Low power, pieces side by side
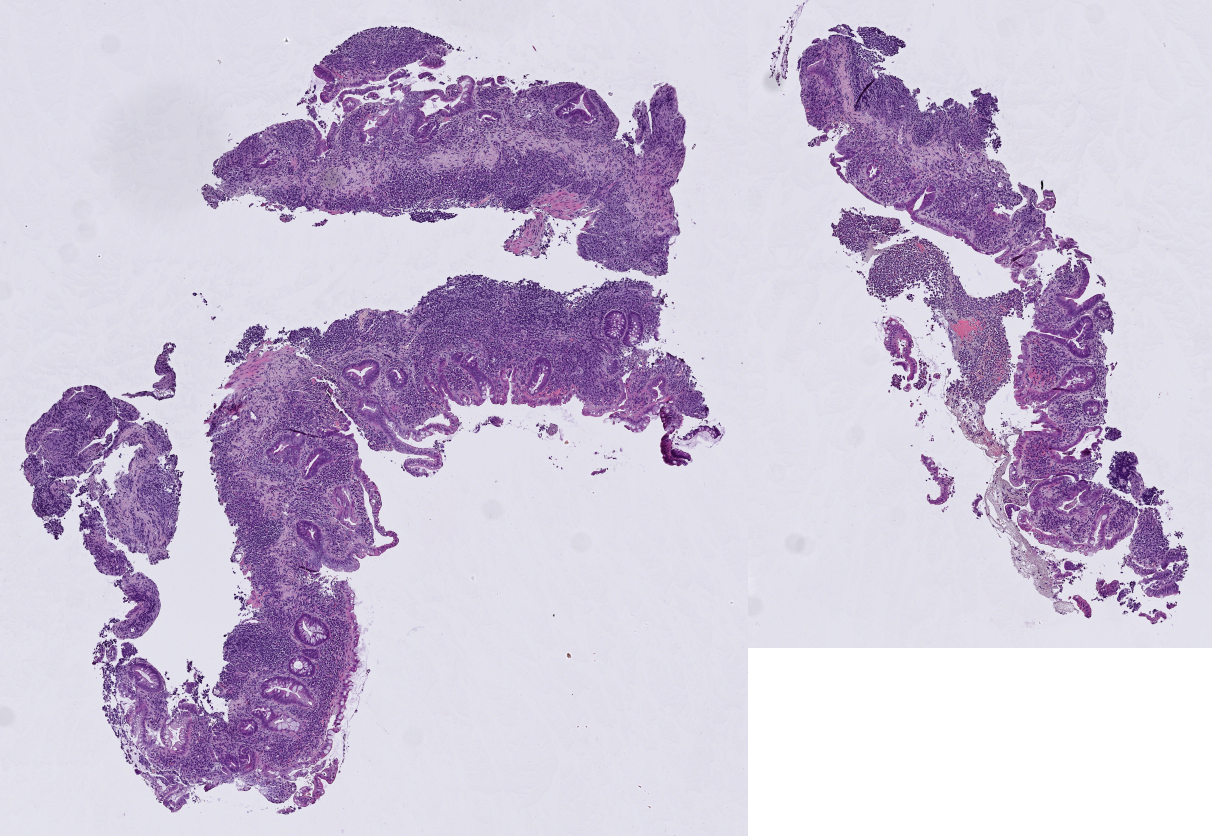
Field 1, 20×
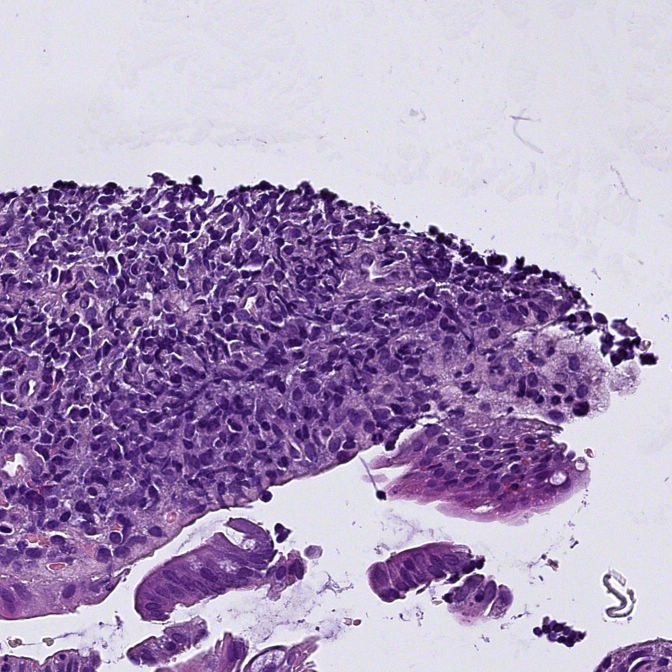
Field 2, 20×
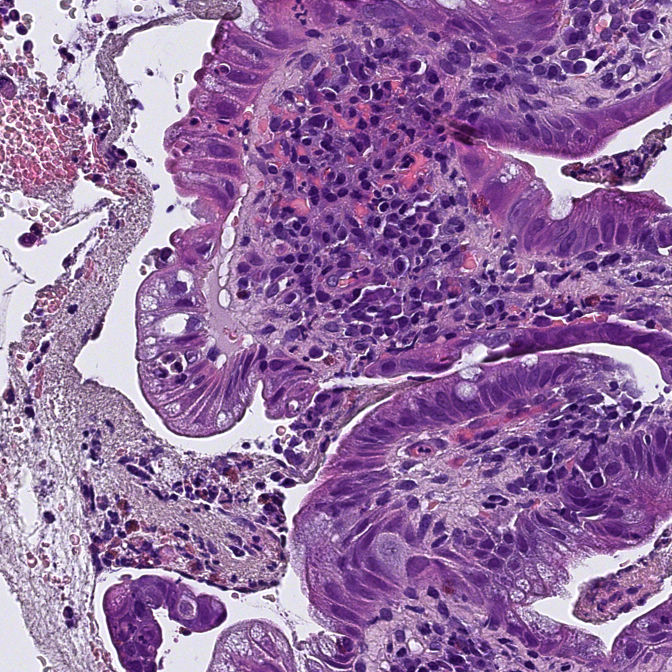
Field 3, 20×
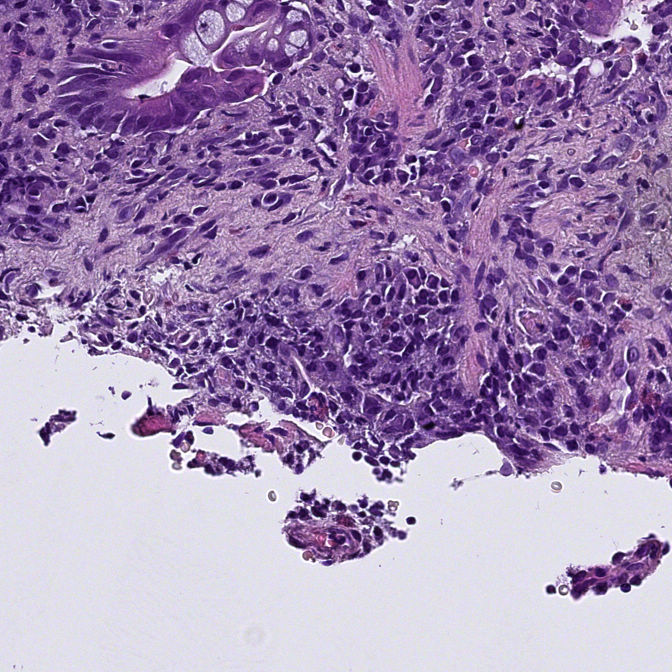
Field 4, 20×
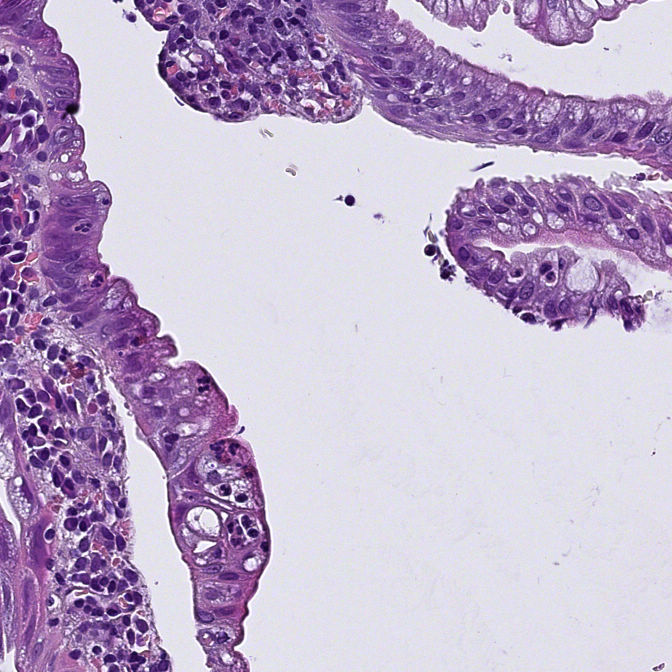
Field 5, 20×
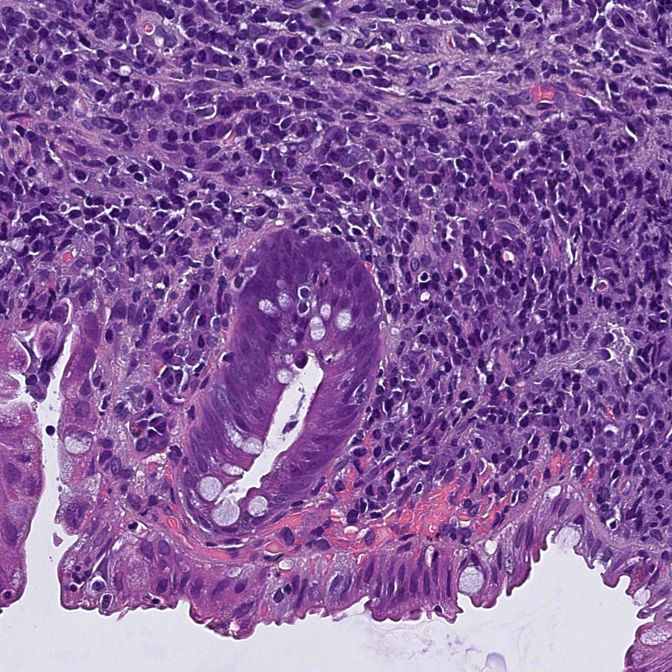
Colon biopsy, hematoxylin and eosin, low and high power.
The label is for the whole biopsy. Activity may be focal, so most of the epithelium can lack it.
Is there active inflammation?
Inflammatory bowel disease, active.